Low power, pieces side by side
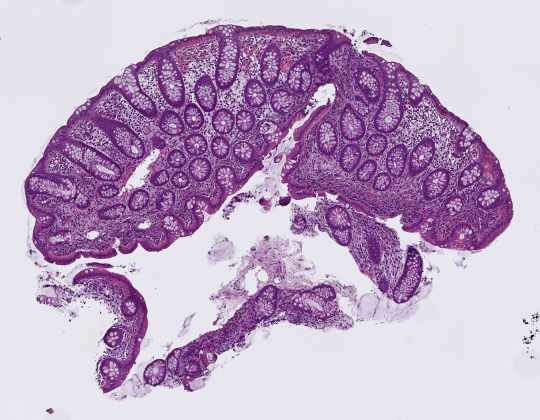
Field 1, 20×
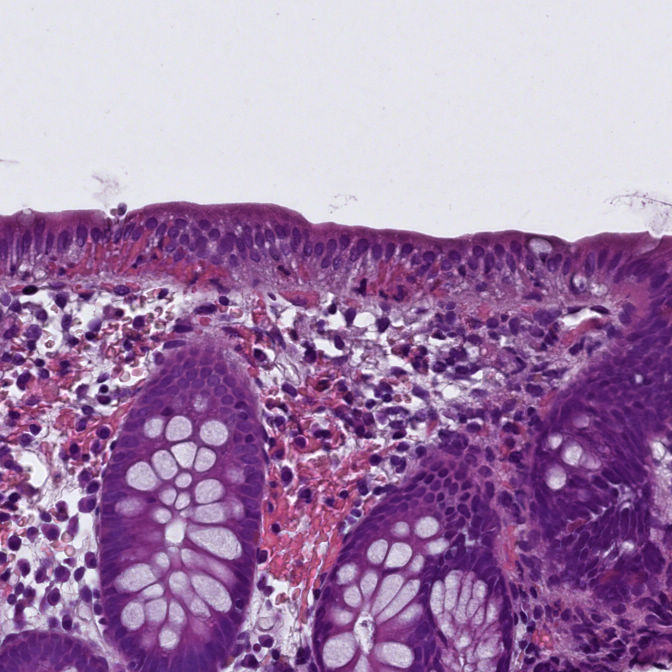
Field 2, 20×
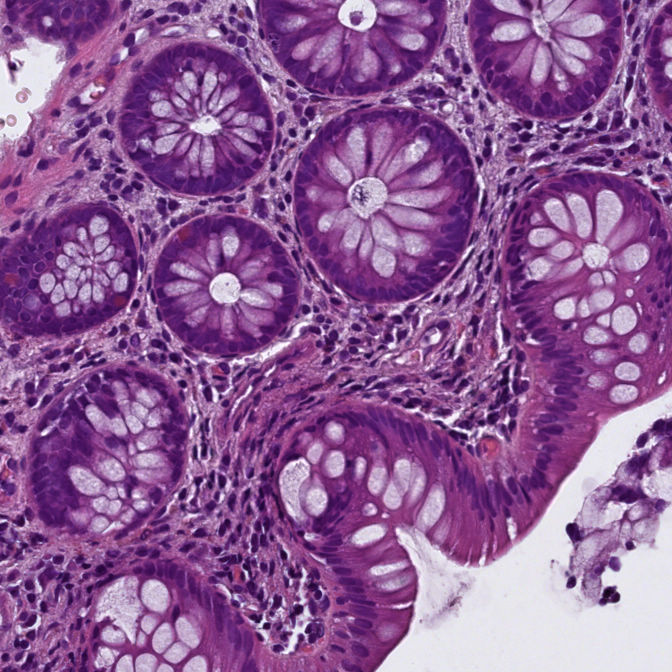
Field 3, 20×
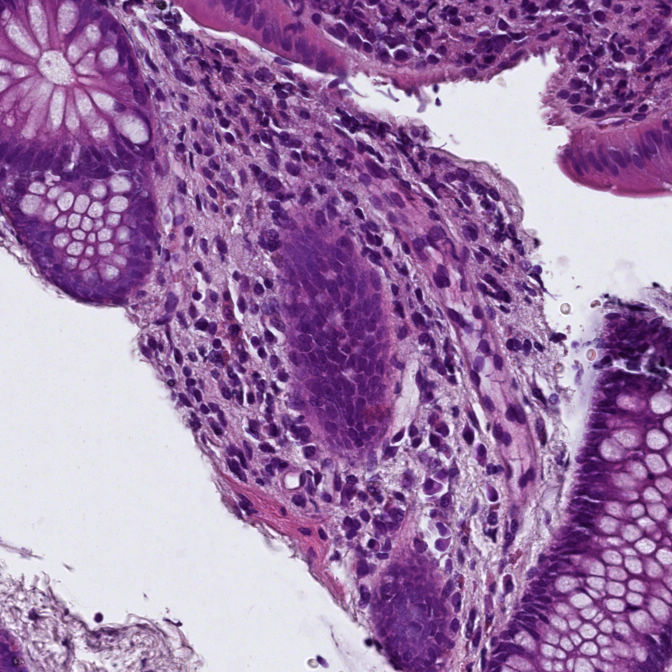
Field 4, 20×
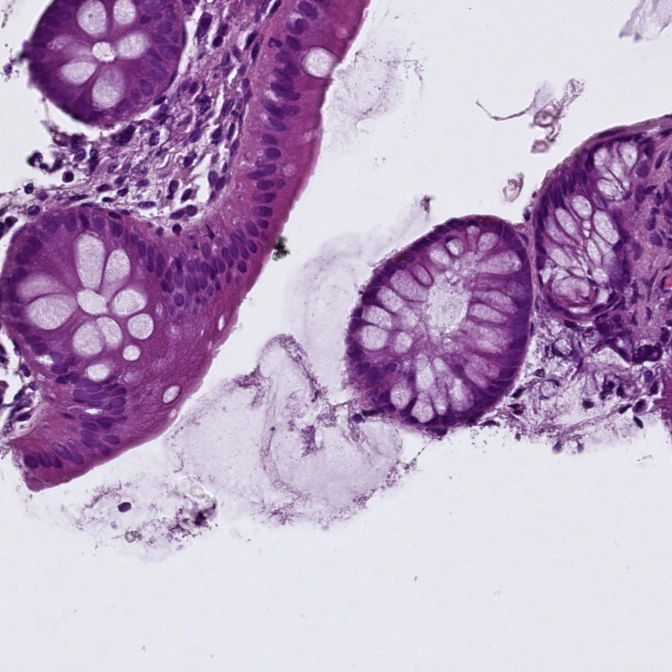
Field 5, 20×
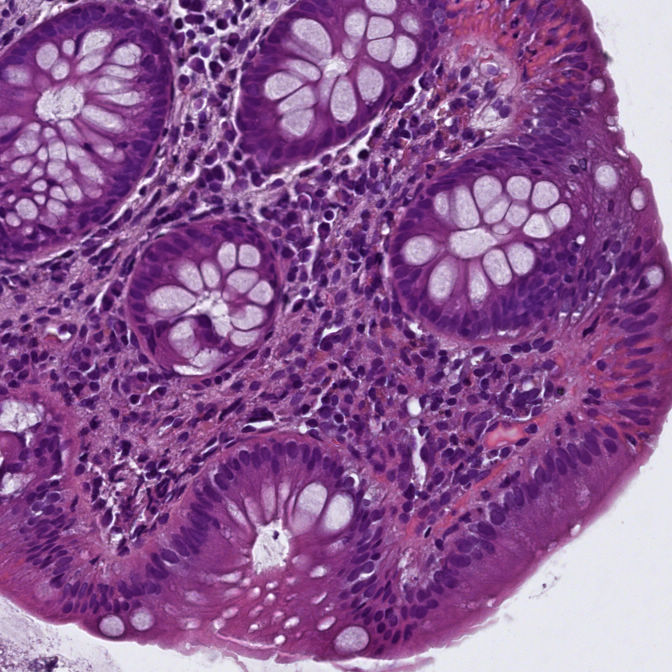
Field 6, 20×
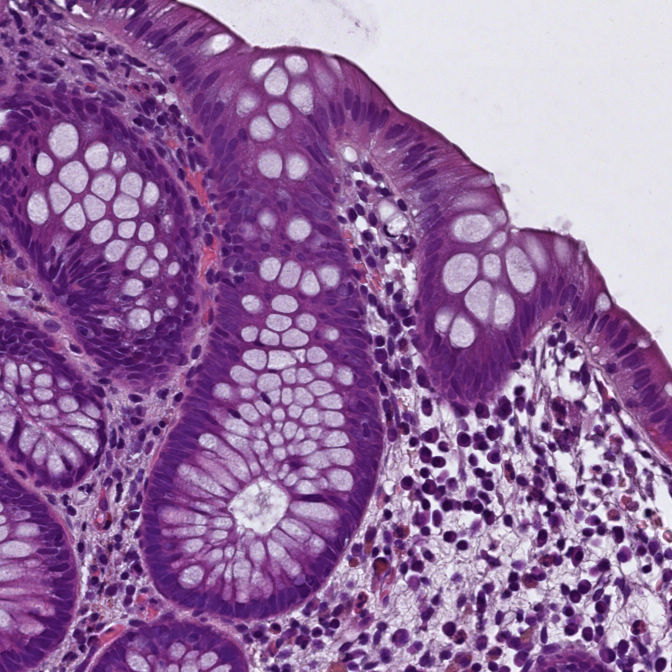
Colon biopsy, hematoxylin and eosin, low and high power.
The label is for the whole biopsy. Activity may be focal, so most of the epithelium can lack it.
No active colitis: no neutrophils within the epithelium.